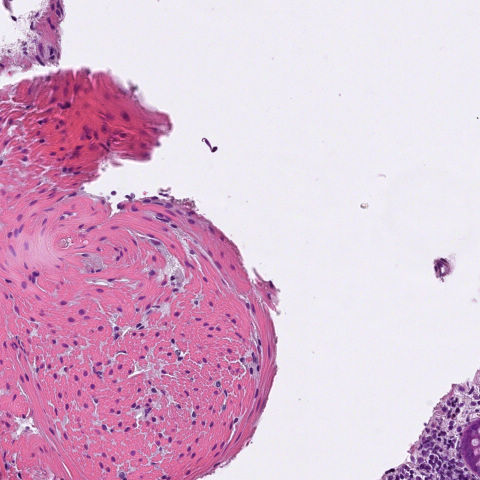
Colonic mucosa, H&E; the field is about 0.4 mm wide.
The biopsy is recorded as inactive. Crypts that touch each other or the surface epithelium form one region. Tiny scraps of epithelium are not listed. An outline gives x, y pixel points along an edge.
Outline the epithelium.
(479, 418) (466, 429) (460, 443) (461, 453) (469, 467) (479, 477)
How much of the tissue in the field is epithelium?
Under 5%.